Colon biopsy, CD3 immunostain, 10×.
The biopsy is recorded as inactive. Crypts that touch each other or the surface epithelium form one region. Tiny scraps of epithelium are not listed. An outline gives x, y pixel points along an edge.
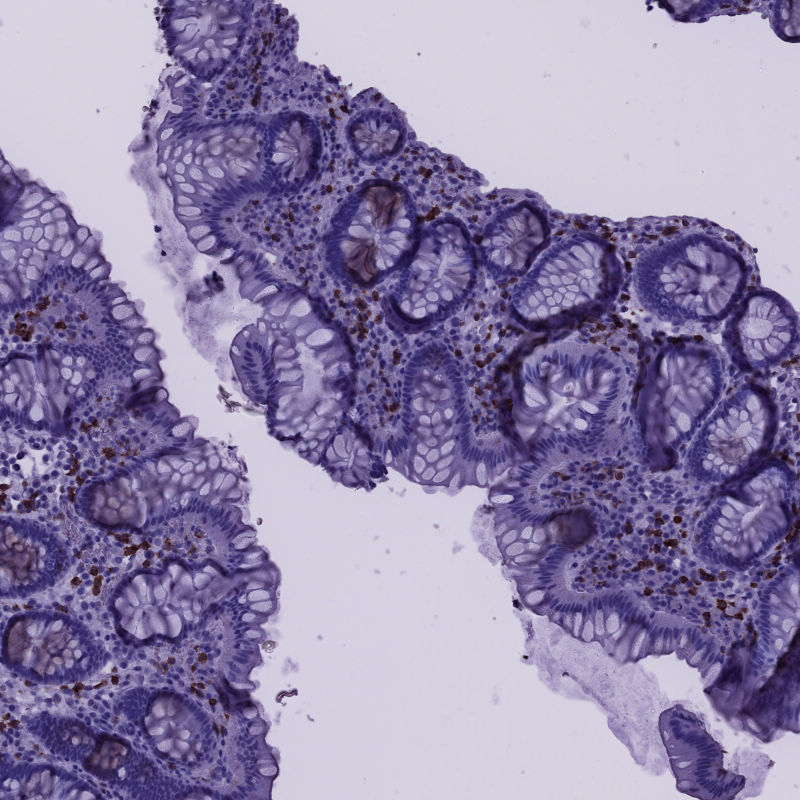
Epithelium:
164,0 161,25 178,67 166,83 183,109 168,113 157,133 157,158 166,167 159,179 192,244 232,268 240,297 262,308 228,350 246,411 264,416 277,440 350,488 395,471 428,488 486,490 478,516 491,518 501,561 532,613 598,644 618,667 664,656 684,661 700,675 715,713 762,743 777,730 799,732 799,554 760,593 756,635 743,646 721,645 706,628 651,611 626,590 572,591 566,570 593,538 595,514 545,512 536,497 542,477 561,462 619,451 671,467 695,436 691,476 726,487 699,524 694,548 705,563 746,569 785,538 795,517 795,474 772,454 779,412 771,390 746,383 711,415 724,384 719,356 707,341 683,335 636,386 626,432 618,421 625,387 618,362 569,342 517,371 514,413 498,437 479,438 461,370 433,343 404,369 396,430 357,415 359,362 348,331 319,298 283,279 235,225 252,198 292,196 311,184 321,133 298,111 207,119 207,88 239,57 253,1
364,110 346,127 346,139 352,152 370,164 392,160 403,150 407,140 405,120 394,109
658,6 669,14 674,20 677,22 682,22 697,18 702,18 712,14 725,0 655,0
773,0 771,4 771,28 775,35 782,41 792,45 798,45 799,0
0,147 0,315 25,312 58,289 89,318 86,340 48,340 0,358 0,428 60,437 113,386 126,394 126,412 159,440 152,451 86,485 77,506 84,521 105,534 185,521 216,547 216,557 137,567 111,589 106,608 116,633 133,645 176,642 212,622 222,624 225,642 215,673 230,717 226,753 233,776 217,787 185,781 129,740 71,715 42,710 19,721 47,751 128,799 275,799 282,758 269,740 272,726 254,675 264,666 268,627 281,611 281,573 249,520 245,475 200,434 200,417 184,414 173,401 160,336 114,278 103,240
324,239 326,269 344,285 372,287 400,274 383,308 403,333 433,327 461,309 482,266 495,277 523,278 509,308 533,332 600,317 622,283 613,248 591,231 556,245 530,271 550,236 548,215 535,202 507,207 473,237 451,215 425,227 409,191 383,178 367,180 340,205
639,258 634,285 645,310 676,325 729,317 724,336 738,365 769,369 798,349 799,320 791,305 751,285 747,265 724,243 694,233
0,623 0,661 40,685 88,681 110,659 88,628 65,613 28,611
0,516 0,598 26,598 66,577 71,558 59,536 33,521
0,765 0,799 106,799 96,788 56,765
118,696 115,708 140,729 154,755 186,767 200,767 208,760 213,724 198,704 171,689 137,687
666,709 658,731 678,789 699,799 735,799 745,784 725,767 721,747 699,717 681,705
Epithelium makes up about 60% of the tissue, in 12 regions, 9 cut by the border.